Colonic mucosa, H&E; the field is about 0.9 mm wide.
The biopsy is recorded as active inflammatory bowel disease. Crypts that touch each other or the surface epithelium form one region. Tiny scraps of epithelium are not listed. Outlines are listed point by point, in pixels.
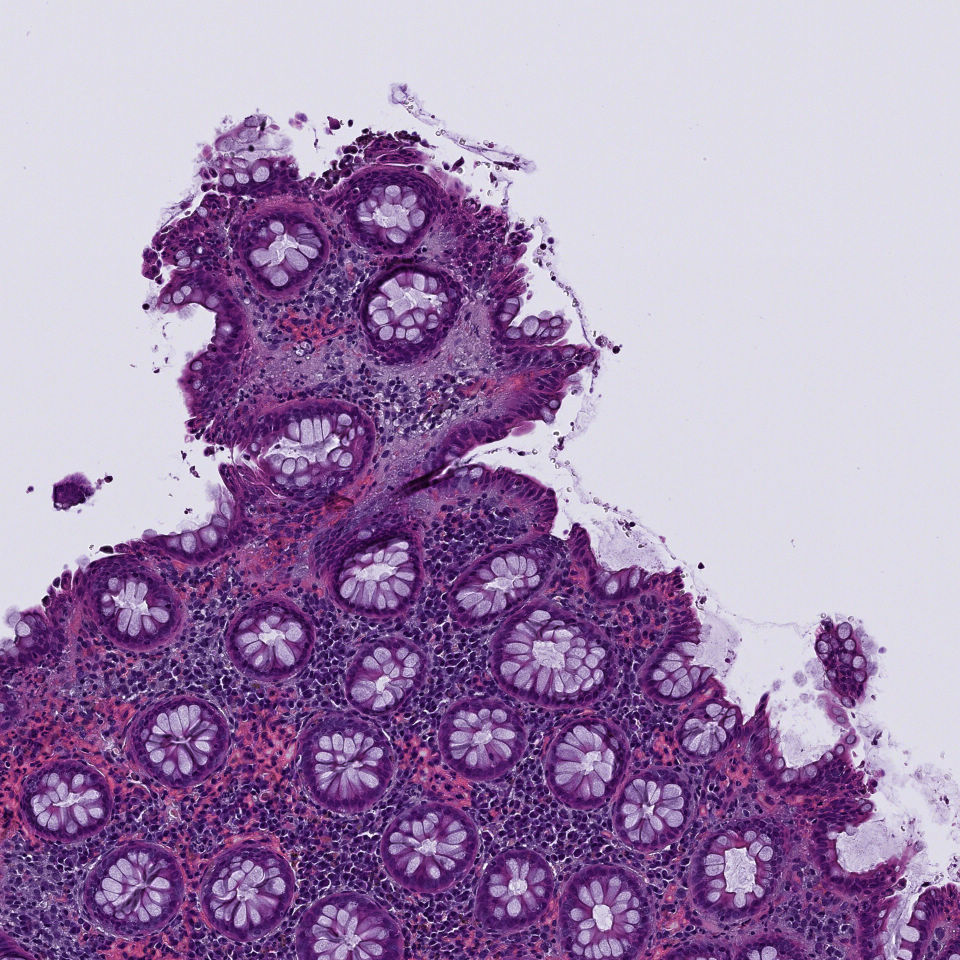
Epithelium:
(223, 134) (215, 144) (212, 164) (218, 190) (207, 195) (190, 215) (154, 235) (151, 245) (142, 251) (140, 272) (153, 280) (162, 267) (170, 271) (170, 280) (157, 300) (161, 311) (171, 314) (201, 306) (214, 314) (209, 344) (178, 378) (194, 417) (187, 424) (197, 438) (204, 434) (217, 444) (243, 452) (250, 461) (220, 465) (226, 491) (206, 523) (180, 532) (146, 535) (129, 545) (120, 543) (112, 556) (88, 565) (80, 563) (74, 571) (66, 568) (47, 590) (45, 610) (30, 609) (19, 615) (14, 636) (0, 649) (0, 736) (22, 716) (16, 681) (54, 648) (70, 642) (80, 616) (97, 623) (116, 643) (134, 650) (159, 645) (178, 630) (182, 604) (149, 568) (152, 559) (172, 557) (190, 565) (203, 564) (258, 535) (259, 505) (287, 503) (311, 508) (326, 503) (363, 477) (375, 449) (376, 434) (370, 420) (353, 405) (311, 400) (277, 408) (242, 405) (233, 410) (227, 406) (236, 389) (250, 332) (246, 311) (221, 273) (224, 221) (240, 208) (241, 197) (255, 199) (256, 211) (244, 215) (232, 227) (233, 240) (254, 285) (271, 297) (284, 298) (318, 270) (327, 258) (329, 243) (310, 212) (275, 199) (312, 199) (343, 213) (353, 239) (375, 253) (408, 252) (426, 235) (440, 240) (439, 268) (409, 263) (395, 266) (363, 291) (361, 324) (384, 363) (410, 366) (444, 344) (463, 302) (462, 286) (451, 275) (464, 276) (473, 289) (491, 293) (488, 316) (500, 347) (500, 367) (514, 382) (501, 402) (484, 415) (447, 429) (426, 459) (403, 480) (312, 535) (307, 545) (308, 566) (335, 602) (362, 616) (390, 618) (415, 603) (425, 578) (419, 537) (423, 525) (450, 501) (481, 493) (500, 496) (524, 512) (531, 532) (477, 560) (454, 585) (450, 606) (468, 627) (484, 626) (511, 609) (520, 610) (492, 641) (492, 671) (506, 691) (526, 702) (573, 709) (600, 699) (616, 681) (613, 646) (597, 628) (561, 606) (540, 600) (528, 602) (546, 586) (558, 555) (566, 550) (599, 601) (614, 604) (650, 594) (667, 609) (666, 639) (645, 668) (642, 682) (652, 699) (687, 706) (675, 734) (685, 756) (698, 763) (711, 763) (739, 750) (748, 756) (765, 788) (788, 799) (827, 800) (812, 828) (808, 851) (826, 884) (861, 899) (852, 959) (922, 959) (938, 924) (952, 921) (959, 927) (959, 886) (949, 883) (928, 889) (904, 918) (897, 894) (906, 884) (904, 860) (892, 856) (859, 871) (843, 864) (840, 837) (866, 822) (875, 807) (864, 777) (854, 765) (851, 735) (815, 761) (789, 765) (781, 750) (779, 732) (771, 724) (767, 701) (763, 698) (752, 715) (746, 714) (728, 699) (727, 689) (710, 668) (695, 662) (693, 650) (701, 644) (702, 627) (679, 573) (649, 572) (636, 565) (612, 569) (599, 560) (589, 533) (577, 522) (568, 522) (564, 539) (554, 534) (559, 505) (552, 489) (509, 467) (493, 467) (470, 457) (478, 447) (526, 433) (537, 422) (551, 423) (568, 390) (580, 384) (579, 373) (594, 357) (587, 347) (566, 339) (568, 325) (559, 315) (545, 313) (516, 320) (524, 303) (527, 271) (521, 258) (530, 234) (526, 230) (511, 232) (505, 212) (496, 213) (490, 205) (465, 199) (460, 185) (443, 185) (414, 169) (413, 165) (425, 163) (424, 154) (390, 135) (376, 138) (365, 149) (355, 144) (343, 147) (344, 156) (333, 161) (316, 178) (311, 172) (302, 178) (289, 156) (259, 156) (254, 160) (244, 156) (245, 149) (237, 146) (245, 135) (243, 130) (236, 128)
(87, 480) (80, 475) (74, 475) (59, 483) (53, 491) (54, 500) (67, 506) (84, 502) (92, 493)
(268, 596) (236, 616) (226, 635) (226, 646) (241, 671) (262, 681) (276, 681) (294, 674) (307, 663) (315, 633) (291, 601)
(399, 637) (366, 645) (355, 658) (346, 678) (346, 696) (350, 703) (376, 718) (386, 717) (406, 705) (421, 689) (427, 676) (427, 656) (413, 643)
(828, 623) (815, 644) (830, 686) (825, 710) (837, 725) (847, 726) (848, 711) (861, 704) (867, 695) (873, 666) (859, 633) (851, 625)
(53, 760) (34, 770) (21, 784) (18, 812) (31, 833) (73, 843) (95, 834) (106, 824) (113, 806) (112, 791) (95, 769) (78, 761)
(193, 697) (158, 703) (136, 720) (128, 734) (128, 750) (135, 765) (176, 790) (193, 786) (211, 774) (229, 741) (224, 718)
(319, 717) (298, 741) (301, 773) (312, 796) (335, 811) (353, 813) (370, 806) (383, 794) (394, 771) (391, 745) (382, 732) (343, 715)
(474, 697) (457, 703) (444, 716) (439, 742) (451, 768) (467, 779) (486, 781) (516, 764) (527, 734) (513, 709) (496, 699)
(569, 722) (546, 761) (554, 793) (580, 809) (597, 807) (617, 793) (613, 818) (623, 842) (651, 852) (675, 841) (693, 814) (690, 784) (667, 768) (639, 771) (623, 783) (631, 755) (620, 730) (596, 716)
(139, 841) (106, 857) (84, 887) (84, 904) (102, 926) (126, 937) (152, 932) (167, 923) (178, 909) (185, 888) (176, 858) (160, 847)
(240, 842) (221, 855) (206, 874) (201, 903) (207, 920) (218, 931) (247, 940) (271, 931) (283, 919) (295, 884) (289, 864) (280, 853) (258, 843)
(296, 937) (301, 959) (400, 959) (396, 923) (352, 892) (319, 901) (305, 915)
(450, 803) (417, 806) (399, 816) (385, 832) (382, 859) (401, 884) (422, 892) (439, 890) (472, 864) (479, 846) (478, 833) (471, 820)
(542, 857) (528, 850) (507, 851) (487, 866) (477, 894) (476, 916) (483, 926) (511, 931) (544, 915) (553, 898) (555, 880)
(584, 870) (569, 883) (558, 909) (559, 942) (566, 959) (635, 959) (653, 925) (648, 893) (635, 875) (621, 867)
(773, 818) (732, 819) (705, 839) (692, 862) (691, 892) (698, 908) (713, 921) (731, 923) (752, 917) (775, 893) (791, 840)
(0, 931) (0, 959) (34, 959) (16, 942)
(810, 959) (801, 945) (775, 933) (732, 941) (701, 937) (660, 959)
Epithelium makes up about 50% of the tissue, in 19 regions, 5 cut by the border.